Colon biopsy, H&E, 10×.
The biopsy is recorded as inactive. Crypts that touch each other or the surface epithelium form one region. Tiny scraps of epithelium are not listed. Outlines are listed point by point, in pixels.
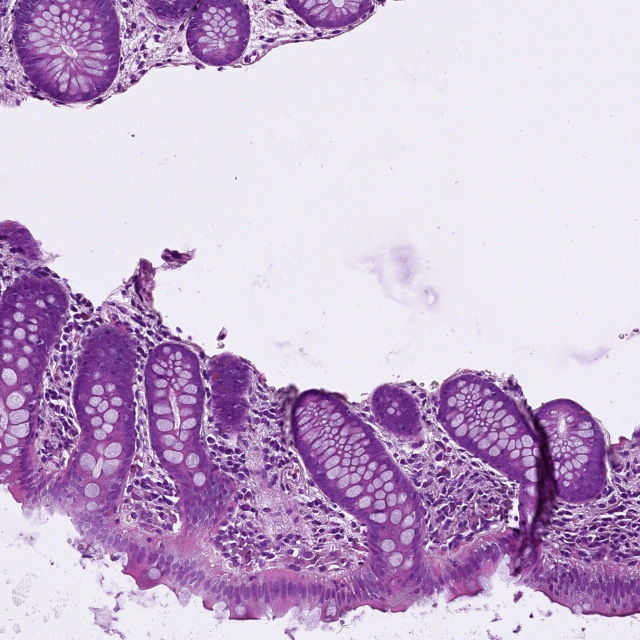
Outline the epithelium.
21,0 12,41 32,83 66,104 84,104 105,93 122,58 114,1
146,0 160,20 169,24 188,21 189,49 204,63 225,67 244,53 252,23 243,0
285,0 309,25 324,30 340,29 357,23 366,16 373,4 372,0
1,223 0,241 8,245 10,252 17,255 21,263 29,266 41,260 38,243 27,228 14,221
5,292 0,303 0,483 27,510 43,507 68,516 82,537 80,550 100,547 122,563 140,588 164,585 178,594 200,596 205,609 218,607 235,621 276,619 291,610 331,623 363,606 403,613 440,594 447,602 476,596 503,565 516,586 540,592 575,613 608,618 639,614 639,572 620,565 554,562 542,550 550,505 555,500 580,504 595,499 608,479 603,431 573,400 549,401 529,420 489,379 465,373 443,384 437,419 453,441 517,483 519,519 515,526 486,534 458,555 438,561 424,549 427,524 421,497 373,429 337,394 322,389 301,393 289,416 293,445 320,490 365,527 366,555 338,576 273,569 238,575 204,548 234,509 237,488 210,459 202,437 206,393 196,354 182,344 163,343 145,366 152,449 178,485 182,505 177,534 148,536 127,526 119,514 137,439 132,337 107,326 85,342 73,389 81,437 67,466 48,470 36,457 42,385 69,300 54,280 32,276
222,354 212,362 213,411 219,425 235,433 242,428 249,409 247,392 252,377 241,359
379,387 372,397 372,410 379,423 402,438 419,434 422,420 414,399 395,384
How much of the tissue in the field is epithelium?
About 60%.